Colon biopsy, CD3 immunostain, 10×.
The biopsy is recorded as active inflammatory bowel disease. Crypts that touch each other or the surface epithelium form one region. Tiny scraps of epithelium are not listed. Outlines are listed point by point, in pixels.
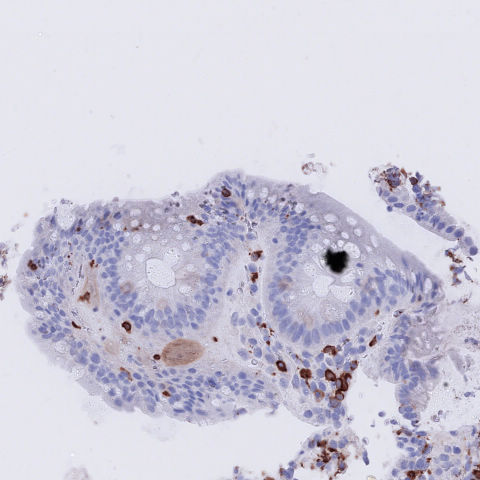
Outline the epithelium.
38,221 17,271 29,334 110,408 198,425 277,411 275,377 209,347 233,269 263,238 265,310 290,344 312,350 401,311 369,371 423,425 447,358 444,281 328,194 226,170 176,198; excluding 79,280 83,281 91,300 120,321 130,336 139,337 156,350 156,365 149,368 139,365 132,367 118,358 116,345 110,342 101,344 81,333 75,319 76,313 71,306 74,287; excluding 149,260 159,260 168,265 168,268 173,274 173,277 168,281 171,284 169,287 165,288 159,284 155,285 149,280 147,270 147,262
392,165 378,180 378,194 390,211 407,216 445,241 454,242 455,250 473,260 479,253 479,246 446,210 446,201 439,187 421,175 409,179 399,167
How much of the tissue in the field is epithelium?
About 70%.